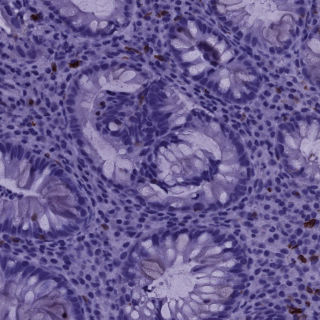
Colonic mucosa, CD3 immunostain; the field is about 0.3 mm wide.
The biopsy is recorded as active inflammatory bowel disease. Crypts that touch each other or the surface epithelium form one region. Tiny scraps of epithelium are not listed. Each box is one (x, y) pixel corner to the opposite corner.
Epithelium:
(0, 0) to (48, 61)
(37, 0) to (135, 39)
(65, 60) to (254, 215)
(165, 15) to (261, 104)
(207, 0) to (309, 56)
(274, 113) to (319, 184)
(298, 22) to (319, 89)
(0, 254) to (85, 319)
(0, 141) to (88, 240)
(114, 226) to (248, 319)
Epithelium makes up about 60% of the tissue, in 10 regions, 8 cut by the border.